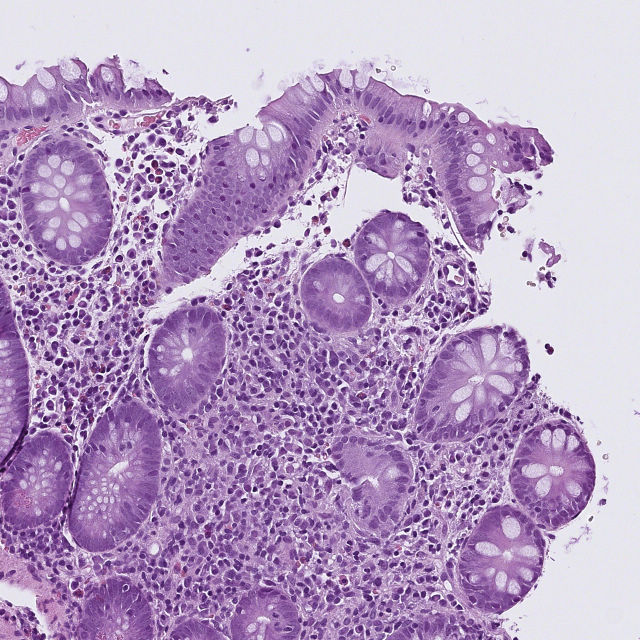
Colonic mucosa, H&E; the field is about 0.6 mm wide.
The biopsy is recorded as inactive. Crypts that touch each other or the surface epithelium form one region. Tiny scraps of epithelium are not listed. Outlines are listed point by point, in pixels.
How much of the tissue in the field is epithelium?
About 40%.
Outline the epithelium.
172,94 153,78 144,79 139,86 129,86 118,58 109,59 91,72 76,60 80,74 73,79 67,78 59,67 47,68 51,84 37,75 22,85 0,76 0,128 68,119 87,105 148,111 168,102
553,151 534,128 485,123 459,104 402,95 371,77 361,85 355,71 348,85 340,70 319,73 319,87 297,84 259,113 265,146 254,137 244,141 239,129 209,143 197,189 162,240 161,278 169,285 189,284 270,218 308,175 321,135 340,111 354,110 381,133 358,156 384,178 397,174 416,145 431,151 453,218 472,249 490,234 493,216 524,207 533,188 508,177 493,196 494,172 533,171 548,164
55,138 26,160 22,210 35,245 58,262 78,266 107,245 114,209 95,156 77,140
424,227 396,211 373,218 355,244 355,265 326,258 304,277 301,296 310,317 331,330 349,333 368,321 373,307 371,289 394,303 410,298 421,287 430,266 431,245
0,275 0,469 15,458 2,485 2,512 20,530 65,513 78,545 92,552 116,547 139,530 157,499 163,453 158,423 135,401 107,411 84,447 76,474 69,448 58,435 43,432 25,444 30,366
205,306 184,307 170,315 148,351 148,377 156,394 180,414 206,395 224,362 225,326 219,315
516,331 480,327 457,335 441,351 416,406 415,427 423,439 455,442 506,412 531,369 526,343
345,429 333,444 332,458 352,485 359,524 388,536 399,523 408,495 411,462 393,443
569,423 544,423 516,452 511,488 533,517 501,506 489,512 468,539 458,574 462,595 471,607 499,614 521,602 541,576 546,543 535,522 555,532 586,507 596,483 596,464 584,437
91,590 78,624 77,639 154,639 153,611 132,581 114,577
168,639 226,639 210,625 195,619 180,624
240,597 230,624 232,639 297,639 301,628 299,615 284,591 256,585
471,630 454,617 435,614 407,619 388,639 473,639